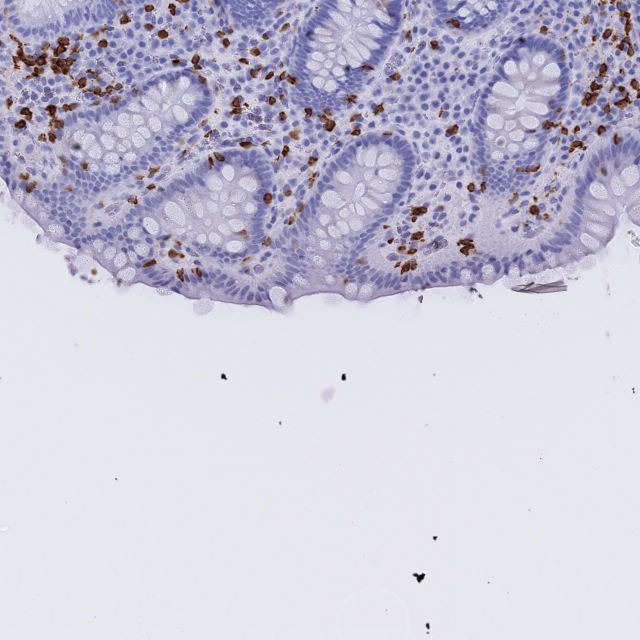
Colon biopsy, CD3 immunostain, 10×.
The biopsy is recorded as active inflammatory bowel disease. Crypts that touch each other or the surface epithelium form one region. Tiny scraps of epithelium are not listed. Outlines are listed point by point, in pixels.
Epithelium:
0,107 0,179 11,200 55,245 90,258 120,286 141,284 161,296 283,314 314,295 371,303 474,289 579,264 608,247 623,216 639,228 639,135 620,131 587,154 565,211 537,240 487,238 415,267 389,265 381,236 413,188 418,157 406,138 370,132 329,162 275,232 272,268 248,276 234,270 263,249 275,199 274,171 259,149 215,152 122,213 98,217 111,194 171,161 212,113 216,94 205,76 170,70 62,116 52,131 57,170 40,177 15,160
2,19 25,42 49,42 169,0 1,0
222,0 234,28 242,32 260,29 292,0
406,0 320,0 294,41 287,77 294,105 311,116 352,108 395,44
426,0 442,26 464,35 490,30 507,15 513,0
548,37 519,38 499,59 479,97 470,128 471,164 478,191 492,204 518,201 535,185 553,130 569,103 568,55
Epithelium makes up about 55% of the tissue, in 6 regions, 5 cut by the border.